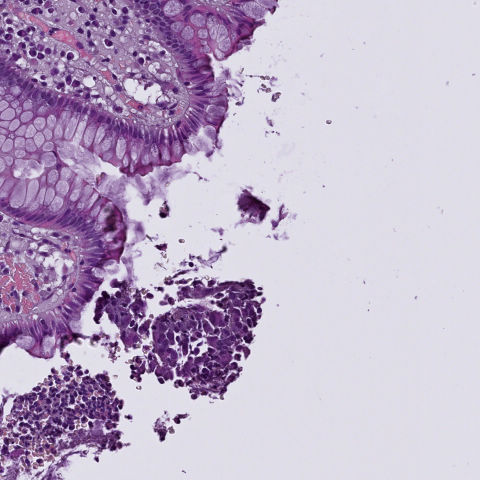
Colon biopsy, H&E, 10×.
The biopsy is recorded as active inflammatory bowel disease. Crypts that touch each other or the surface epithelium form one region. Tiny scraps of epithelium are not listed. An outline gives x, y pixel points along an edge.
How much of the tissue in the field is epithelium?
About 45%.
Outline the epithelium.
(261, 0) (120, 0) (172, 54) (190, 95) (190, 109) (166, 121) (126, 119) (43, 87) (0, 47) (0, 210) (71, 235) (79, 253) (76, 277) (48, 308) (0, 318) (0, 358) (13, 345) (48, 359) (76, 339) (128, 243) (131, 223) (122, 203) (70, 166) (60, 146) (73, 144) (133, 179) (198, 152) (216, 138) (229, 108) (215, 63) (248, 44) (262, 20)
(114, 281) (119, 291) (102, 294) (92, 319) (98, 321) (106, 311) (121, 329) (124, 348) (141, 348) (145, 356) (135, 356) (129, 362) (130, 377) (139, 382) (143, 374) (153, 373) (160, 383) (172, 380) (176, 387) (188, 387) (193, 397) (222, 396) (242, 370) (238, 362) (250, 354) (252, 329) (261, 314) (261, 304) (254, 299) (261, 292) (250, 280) (216, 283) (211, 279) (203, 286) (195, 280) (180, 289) (179, 297) (211, 296) (210, 303) (217, 310) (202, 303) (190, 304) (135, 323) (133, 318) (143, 315) (140, 292) (131, 303) (128, 282)